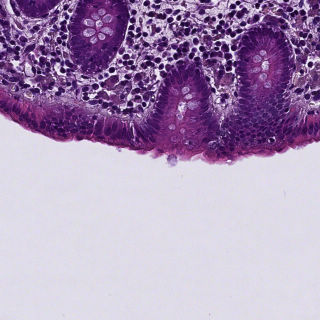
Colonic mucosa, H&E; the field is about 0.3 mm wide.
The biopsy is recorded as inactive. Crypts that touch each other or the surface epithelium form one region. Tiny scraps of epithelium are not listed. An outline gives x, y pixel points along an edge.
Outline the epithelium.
319,142 319,107 307,109 287,93 295,70 285,34 270,21 241,38 237,93 224,117 213,105 203,73 189,62 168,70 152,108 141,117 32,100 0,85 1,115 59,142 90,141 185,159 267,157
15,0 21,11 30,17 45,15 62,0
127,0 80,0 69,25 69,49 85,73 100,72 117,54 130,18
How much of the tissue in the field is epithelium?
About 50%.